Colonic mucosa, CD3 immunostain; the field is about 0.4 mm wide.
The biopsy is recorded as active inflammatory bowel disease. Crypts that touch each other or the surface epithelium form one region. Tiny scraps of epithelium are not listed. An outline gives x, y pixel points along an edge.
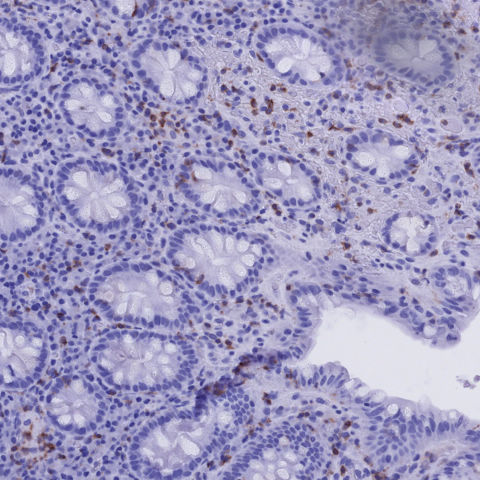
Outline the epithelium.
0,15 0,84 24,85 43,73 46,47 32,27 16,18
67,83 59,96 59,108 68,123 95,139 111,139 122,132 127,113 118,92 89,75 78,76
90,0 98,2 106,11 124,21 143,18 156,5 156,0
142,42 131,54 142,84 172,107 196,107 209,89 205,63 176,42
252,47 253,57 274,75 308,93 334,87 345,74 339,43 295,26 267,28
370,46 373,62 401,80 432,91 445,87 456,76 456,58 436,31 400,25 383,29
0,167 0,239 19,242 43,228 45,193 37,180 21,168
59,169 58,197 83,229 106,234 134,222 145,211 139,188 121,165 79,157
167,249 177,272 217,298 247,292 270,273 298,262 291,249 265,235 213,224 180,229
323,197 322,180 314,168 276,152 257,156 251,164 252,176 230,162 193,157 180,165 175,177 176,187 188,201 219,219 258,213 266,197 292,208 313,206
346,141 345,155 353,169 381,183 408,178 422,157 414,140 382,130 362,130
400,206 384,221 381,229 384,241 409,258 429,256 442,238 438,221 432,214 414,205
0,320 0,386 25,389 40,378 46,366 45,333 31,321
68,374 58,379 50,390 45,410 52,425 81,438 103,423 109,400 105,391 92,380
98,273 89,283 89,298 104,317 148,328 118,330 101,339 92,351 99,374 116,390 131,394 178,390 202,361 196,345 180,332 201,318 191,292 148,263 122,262
479,271 436,266 426,309 401,307 332,283 291,285 287,295 290,324 277,349 243,356 230,373 200,390 193,406 166,412 144,425 131,439 131,466 148,479 188,477 227,447 257,414 260,386 267,384 321,393 348,407 361,419 366,457 380,468 397,466 431,445 447,442 456,455 431,479 479,479 479,419 454,409 381,395 336,362 302,365 330,308 369,312 434,347 453,346 479,310
325,437 308,423 285,421 251,445 220,479 313,479 326,459
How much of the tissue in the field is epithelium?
About 45%.